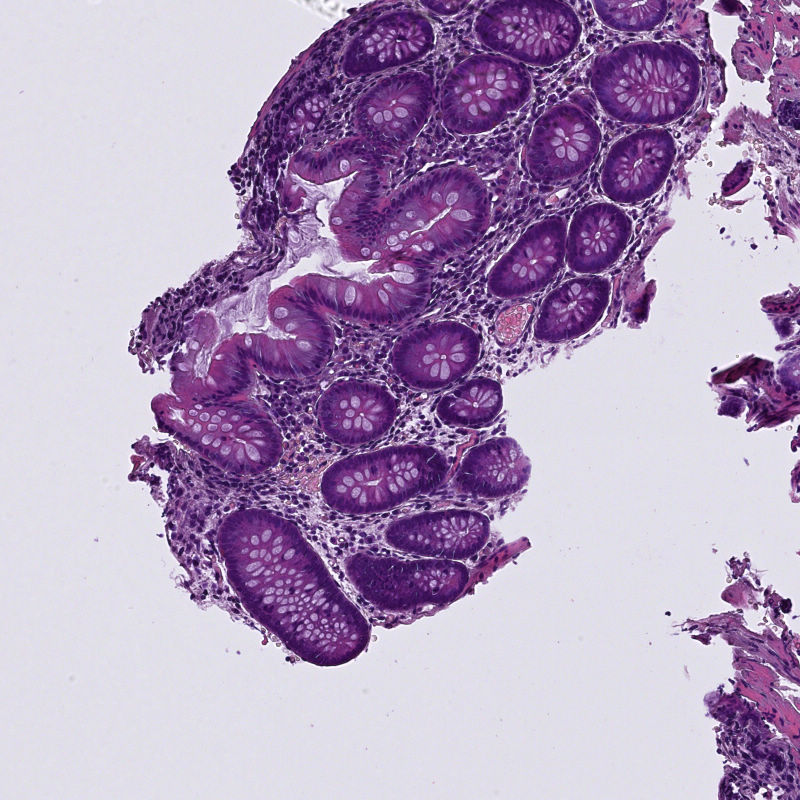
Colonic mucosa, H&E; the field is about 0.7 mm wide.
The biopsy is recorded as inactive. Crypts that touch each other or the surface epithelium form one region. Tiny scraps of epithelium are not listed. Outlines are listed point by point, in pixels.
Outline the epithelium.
(418, 72) (388, 76) (363, 95) (355, 113) (357, 138) (311, 147) (334, 110) (327, 84) (300, 95) (282, 129) (289, 162) (274, 185) (279, 203) (296, 212) (307, 198) (302, 180) (319, 186) (343, 179) (330, 228) (341, 254) (370, 261) (377, 277) (295, 278) (269, 297) (254, 331) (235, 332) (228, 322) (222, 331) (206, 312) (181, 328) (169, 362) (171, 392) (152, 401) (160, 431) (232, 474) (259, 475) (283, 451) (279, 431) (252, 400) (257, 372) (286, 379) (316, 374) (333, 351) (327, 314) (380, 326) (417, 315) (442, 262) (476, 243) (488, 226) (485, 185) (460, 167) (435, 170) (388, 193) (390, 171) (434, 101) (433, 84)
(430, 23) (413, 10) (397, 10) (371, 21) (347, 48) (343, 69) (356, 77) (421, 59) (433, 45)
(428, 10) (444, 17) (450, 17) (461, 12) (472, 0) (421, 0)
(521, 66) (497, 55) (478, 55) (457, 66) (442, 89) (441, 112) (445, 121) (466, 134) (490, 130) (501, 123) (531, 92) (531, 81)
(476, 25) (487, 46) (543, 67) (566, 58) (582, 32) (572, 8) (559, 0) (499, 0) (482, 13)
(576, 104) (565, 103) (550, 110) (537, 123) (526, 146) (526, 162) (541, 181) (551, 183) (578, 175) (598, 152) (600, 131)
(594, 62) (591, 86) (606, 113) (632, 125) (674, 121) (694, 104) (701, 87) (696, 57) (674, 44) (631, 44)
(593, 0) (605, 24) (635, 34) (659, 25) (669, 7) (667, 0)
(630, 222) (617, 207) (598, 203) (579, 212) (569, 228) (558, 218) (539, 223) (493, 268) (489, 287) (510, 299) (543, 289) (566, 262) (582, 273) (605, 270) (626, 248)
(667, 132) (642, 130) (614, 146) (602, 171) (603, 186) (612, 198) (632, 204) (662, 187) (677, 151)
(751, 161) (739, 162) (723, 180) (721, 186) (724, 196) (727, 197) (738, 192) (749, 182) (753, 172) (753, 163)
(350, 380) (325, 394) (319, 404) (319, 421) (331, 438) (355, 446) (385, 435) (397, 416) (398, 406) (382, 387)
(479, 337) (454, 321) (428, 324) (399, 342) (392, 364) (399, 376) (416, 389) (440, 389) (474, 368) (481, 349)
(500, 385) (486, 377) (474, 378) (446, 395) (438, 405) (438, 414) (454, 426) (479, 428) (488, 425) (498, 416) (504, 403)
(610, 285) (596, 277) (581, 277) (554, 290) (541, 307) (536, 336) (548, 343) (560, 343) (589, 331) (608, 304)
(799, 353) (786, 360) (778, 371) (778, 380) (784, 392) (790, 397) (799, 395)
(229, 515) (218, 545) (249, 613) (313, 664) (335, 667) (355, 659) (367, 647) (370, 627) (299, 529) (261, 509)
(449, 465) (432, 447) (391, 446) (337, 462) (324, 475) (321, 492) (342, 513) (378, 513) (442, 487)
(490, 523) (480, 512) (467, 508) (401, 518) (388, 528) (387, 541) (397, 549) (427, 559) (399, 561) (357, 554) (348, 562) (347, 574) (358, 590) (382, 610) (397, 613) (424, 606) (443, 608) (458, 600) (471, 584) (471, 574) (461, 561) (485, 545) (491, 532)
(530, 460) (514, 439) (495, 438) (475, 447) (467, 455) (457, 472) (455, 483) (467, 494) (491, 499) (508, 496) (528, 482) (532, 469)
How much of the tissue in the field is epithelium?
About 45%.